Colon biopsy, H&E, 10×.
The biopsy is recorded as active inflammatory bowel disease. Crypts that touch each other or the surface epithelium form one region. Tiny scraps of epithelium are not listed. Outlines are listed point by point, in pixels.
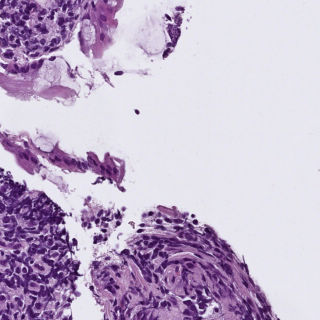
Epithelium:
0,125 1,145 13,154 17,163 30,174 40,172 44,167 41,160 45,159 52,165 70,172 84,173 92,170 98,176 99,182 108,181 119,186 124,179 126,165 124,161 107,154 101,161 96,154 89,152 85,160 78,160 62,150 57,143 49,150 44,150 26,132 19,134 2,132
79,97 79,92 64,84 68,62 62,55 44,56 21,64 13,60 1,66 0,87 13,98 22,101 42,98 71,106
124,0 96,0 79,24 77,37 82,53 99,57 113,42 119,23 116,14
Epithelium makes up about 15% of the tissue, in 3 regions, 3 cut by the border.